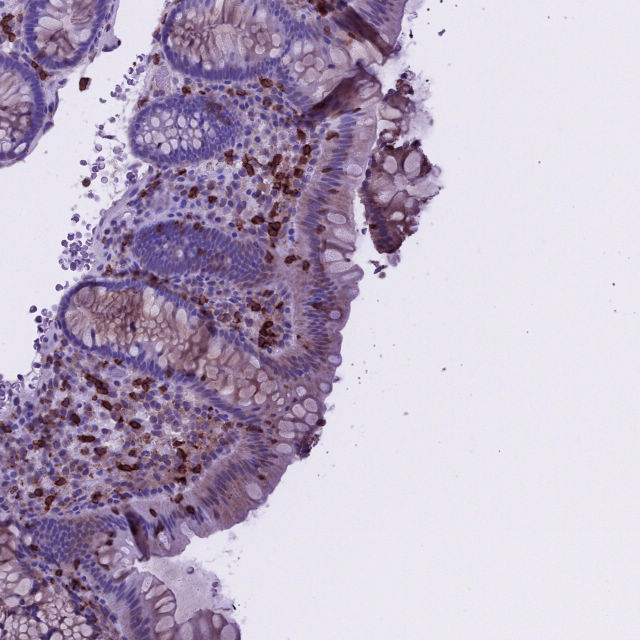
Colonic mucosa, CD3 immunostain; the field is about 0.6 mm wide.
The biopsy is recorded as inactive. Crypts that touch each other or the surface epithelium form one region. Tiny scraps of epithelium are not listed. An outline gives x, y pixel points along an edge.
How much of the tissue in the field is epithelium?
About 55%.
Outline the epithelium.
0,53 0,162 19,161 41,132 46,93 29,67
408,0 358,0 328,19 307,19 283,0 175,0 162,20 161,45 182,75 273,83 305,115 335,121 299,211 309,261 291,278 296,340 271,357 190,298 145,279 86,279 62,298 57,320 76,349 186,387 230,414 241,441 173,501 0,519 0,639 102,636 79,593 37,572 32,557 84,572 117,610 128,639 242,639 224,615 187,615 171,585 137,565 181,555 193,537 228,529 262,506 324,424 363,278 353,261 360,179 373,242 392,265 425,201 415,188 428,161 417,144 397,143 409,114 375,71 397,53
33,60 52,70 69,70 80,64 111,20 111,0 31,0 25,11 24,35
128,140 141,160 193,166 215,158 250,128 232,107 209,96 174,95 145,105 128,128
133,235 135,258 160,275 204,272 240,287 259,288 273,283 280,272 276,253 265,244 198,223 160,221